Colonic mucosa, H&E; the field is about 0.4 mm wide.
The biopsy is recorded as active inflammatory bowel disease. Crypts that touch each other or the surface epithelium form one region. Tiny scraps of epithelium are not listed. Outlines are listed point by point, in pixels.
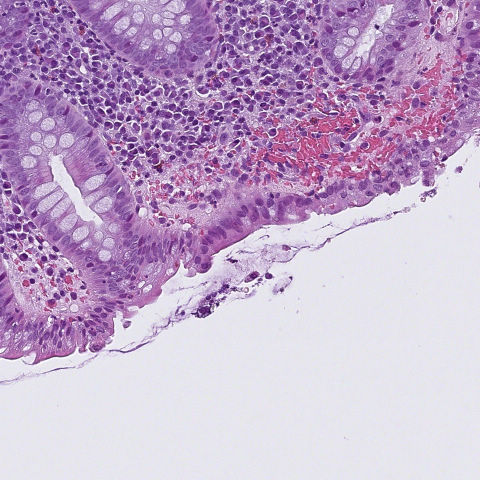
Epithelium:
479,0 469,0 461,26 465,83 458,112 439,136 408,143 379,170 344,175 323,191 238,195 197,229 150,224 97,134 71,106 31,81 10,86 0,97 4,166 26,213 85,278 87,299 68,315 25,308 0,255 0,359 33,354 37,364 87,347 100,350 115,332 114,319 155,301 181,266 204,273 216,254 262,227 361,207 401,184 432,185 450,155 471,137 479,143; excluding 52,155 62,156 62,162 82,197 85,199 91,200 90,208 101,220 101,224 99,226 79,216 72,203 68,204 65,203 66,199 64,196 58,198 50,205 46,204 46,201 48,199 55,196 61,191 60,186 56,184 56,181 54,179 51,165
0,0 0,49 14,54 17,44 24,38 29,27 31,12 26,0
69,0 109,45 159,77 192,73 216,43 203,0
324,21 321,53 344,80 370,83 407,61 426,15 422,0 343,0
Epithelium makes up about 40% of the tissue, in 4 regions, 4 cut by the border.